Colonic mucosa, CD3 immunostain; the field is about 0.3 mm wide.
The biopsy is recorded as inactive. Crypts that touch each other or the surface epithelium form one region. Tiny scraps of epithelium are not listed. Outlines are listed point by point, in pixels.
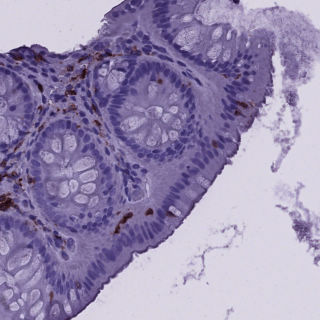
Epithelium:
0,66 0,151 19,146 29,134 36,116 36,102 26,82
274,34 204,22 198,8 206,0 124,0 107,14 102,32 144,28 205,85 156,60 98,61 93,93 117,139 146,169 150,191 128,200 88,132 69,119 49,124 31,151 28,182 44,218 76,240 76,251 64,262 29,222 0,215 0,319 73,319 136,255 186,220 273,93
Epithelium makes up about 65% of the tissue, in 2 regions, 2 cut by the border.